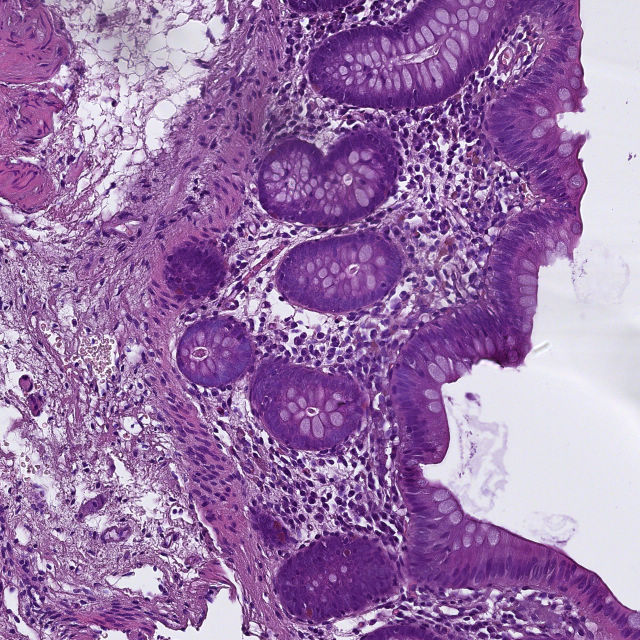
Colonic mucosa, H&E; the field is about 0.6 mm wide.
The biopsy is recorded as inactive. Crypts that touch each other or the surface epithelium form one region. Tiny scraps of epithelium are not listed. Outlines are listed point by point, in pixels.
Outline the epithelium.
(287, 0) (293, 10) (304, 15) (331, 11) (356, 0)
(339, 33) (309, 59) (315, 91) (345, 105) (393, 111) (455, 94) (523, 17) (541, 28) (536, 61) (488, 114) (496, 153) (526, 181) (533, 206) (498, 237) (477, 292) (436, 311) (390, 374) (397, 421) (393, 471) (408, 517) (404, 564) (409, 579) (424, 586) (549, 590) (568, 598) (603, 638) (639, 639) (639, 611) (624, 605) (596, 573) (556, 547) (470, 515) (454, 493) (424, 473) (425, 466) (443, 461) (450, 445) (443, 386) (480, 361) (522, 363) (532, 347) (540, 268) (570, 255) (583, 232) (588, 180) (579, 154) (585, 141) (558, 123) (580, 107) (587, 90) (581, 1) (422, 0) (391, 26)
(169, 243) (162, 255) (161, 279) (166, 290) (177, 299) (204, 299) (225, 284) (226, 262) (209, 240) (184, 239)
(400, 152) (388, 135) (375, 129) (356, 131) (326, 153) (306, 141) (289, 139) (257, 167) (258, 198) (272, 217) (283, 222) (324, 228) (355, 222) (389, 197) (400, 169)
(405, 260) (374, 232) (331, 236) (294, 247) (280, 261) (275, 283) (295, 305) (341, 315) (386, 297) (401, 280)
(233, 316) (199, 320) (177, 341) (176, 364) (189, 381) (220, 389) (235, 384) (255, 362) (251, 335)
(248, 385) (249, 398) (267, 430) (302, 451) (342, 443) (361, 425) (367, 410) (364, 393) (351, 379) (281, 359) (265, 360)
(252, 509) (248, 515) (248, 522) (257, 538) (268, 547) (274, 549) (283, 547) (288, 541) (288, 535) (283, 527) (264, 509) (257, 507)
(394, 563) (366, 538) (333, 535) (289, 558) (274, 588) (283, 606) (300, 621) (340, 620) (394, 593) (400, 582)
(362, 639) (445, 639) (421, 625) (406, 623) (381, 627)
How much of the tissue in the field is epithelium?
About 30%.